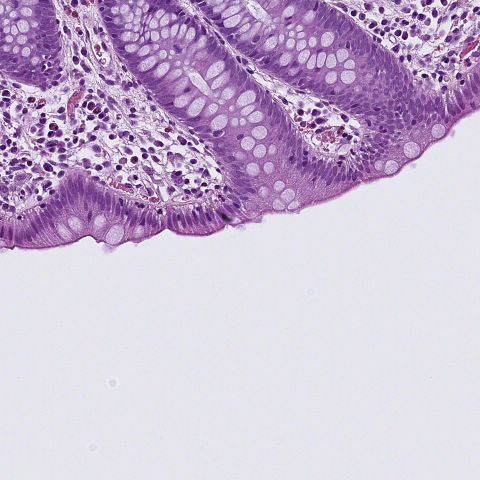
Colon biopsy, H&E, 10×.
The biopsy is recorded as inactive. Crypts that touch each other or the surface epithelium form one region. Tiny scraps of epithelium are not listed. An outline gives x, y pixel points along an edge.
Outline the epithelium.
0,250 40,251 86,237 103,242 112,231 121,233 121,245 164,230 204,237 391,178 479,110 479,62 436,91 322,0 190,0 261,70 359,124 354,150 331,157 305,140 270,93 174,0 98,0 115,51 157,103 212,150 223,188 207,202 152,207 74,172 43,202 0,216
0,0 0,71 41,90 57,87 64,80 64,59 54,3
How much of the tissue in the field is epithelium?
About 60%.